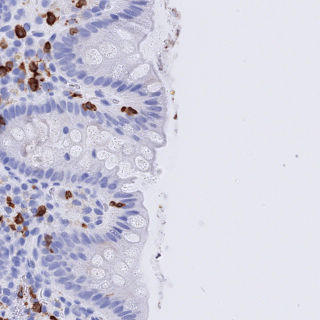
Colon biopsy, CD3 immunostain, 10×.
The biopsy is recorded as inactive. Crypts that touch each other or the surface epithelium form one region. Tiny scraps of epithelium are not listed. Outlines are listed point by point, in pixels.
Epithelium:
116,0 102,17 65,30 52,57 69,80 122,104 108,109 54,97 13,103 0,111 0,164 24,178 105,197 108,223 99,230 46,234 40,265 64,292 107,319 147,319 149,293 136,270 149,216 142,192 124,191 118,172 128,162 146,181 159,173 156,150 167,142 165,55 176,42 167,38 156,60 148,60 140,45 155,31 155,0
Epithelium makes up about 65% of the tissue, in 1 region, 1 cut by the border.